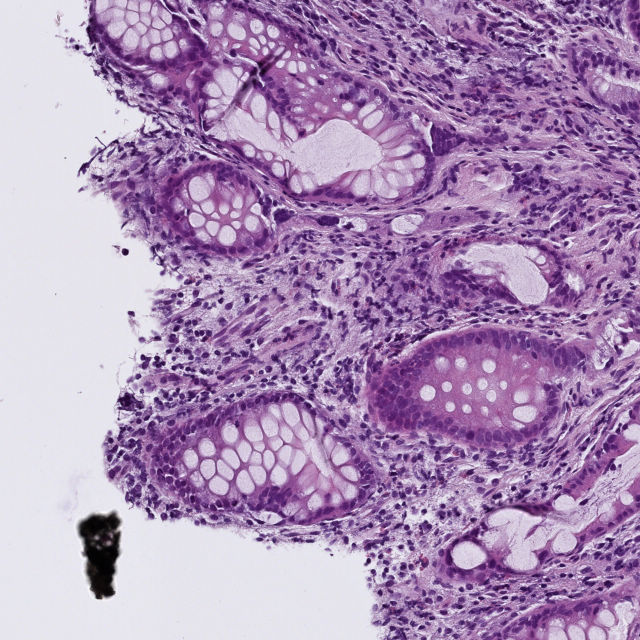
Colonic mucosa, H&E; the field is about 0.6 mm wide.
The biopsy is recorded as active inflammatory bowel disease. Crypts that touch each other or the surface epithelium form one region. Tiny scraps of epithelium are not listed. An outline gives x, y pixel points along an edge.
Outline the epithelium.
89,0 89,35 121,70 295,202 407,207 452,153 509,139 400,103 246,1; excluding 229,120 241,112 253,121 263,123 271,138 285,147 312,135 330,121 345,121 370,137 382,157 373,168 350,170 320,181 312,171 302,170 281,154 243,137 233,137
567,45 563,56 591,100 639,126 639,65 583,44
630,0 626,11 626,25 639,44 639,0
159,186 159,209 169,227 195,251 214,256 264,251 290,227 345,232 369,228 363,218 298,212 222,161 201,160
438,274 441,288 456,302 491,299 531,311 576,311 594,283 550,244 501,234 457,250; excluding 465,262 480,254 495,252 502,247 519,247 524,251 525,259 539,272 545,282 546,293 542,297 532,296 507,282 507,270 500,262 483,261 479,265 466,265
639,296 570,342 501,327 436,337 371,377 368,402 391,432 437,433 479,449 544,435 559,417 562,380 595,379 639,355
380,477 324,409 285,390 168,428 150,467 164,492 199,512 280,528 362,506
639,399 629,407 625,419 594,447 581,468 555,494 542,502 500,503 491,507 476,527 454,540 441,552 436,566 438,574 454,583 477,584 498,579 522,580 532,577 551,565 568,560 589,543 602,538 639,513 638,474 628,486 618,488 612,493 605,512 600,512 581,529 570,533 574,540 571,548 558,549 557,539 553,536 542,547 531,552 535,559 534,565 523,568 510,562 514,546 508,539 507,532 493,523 493,518 502,511 517,511 537,519 525,535 528,540 538,530 548,530 554,526 573,526 578,502 614,467 616,460 637,443 628,433 633,428 639,429; excluding 455,552 462,545 472,545 480,550 484,555 484,559 478,564 467,568 459,565 456,562
639,584 629,582 581,601 555,601 525,614 492,639 608,639 623,603 633,607 625,639 633,639 639,632
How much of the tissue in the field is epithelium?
About 40%.